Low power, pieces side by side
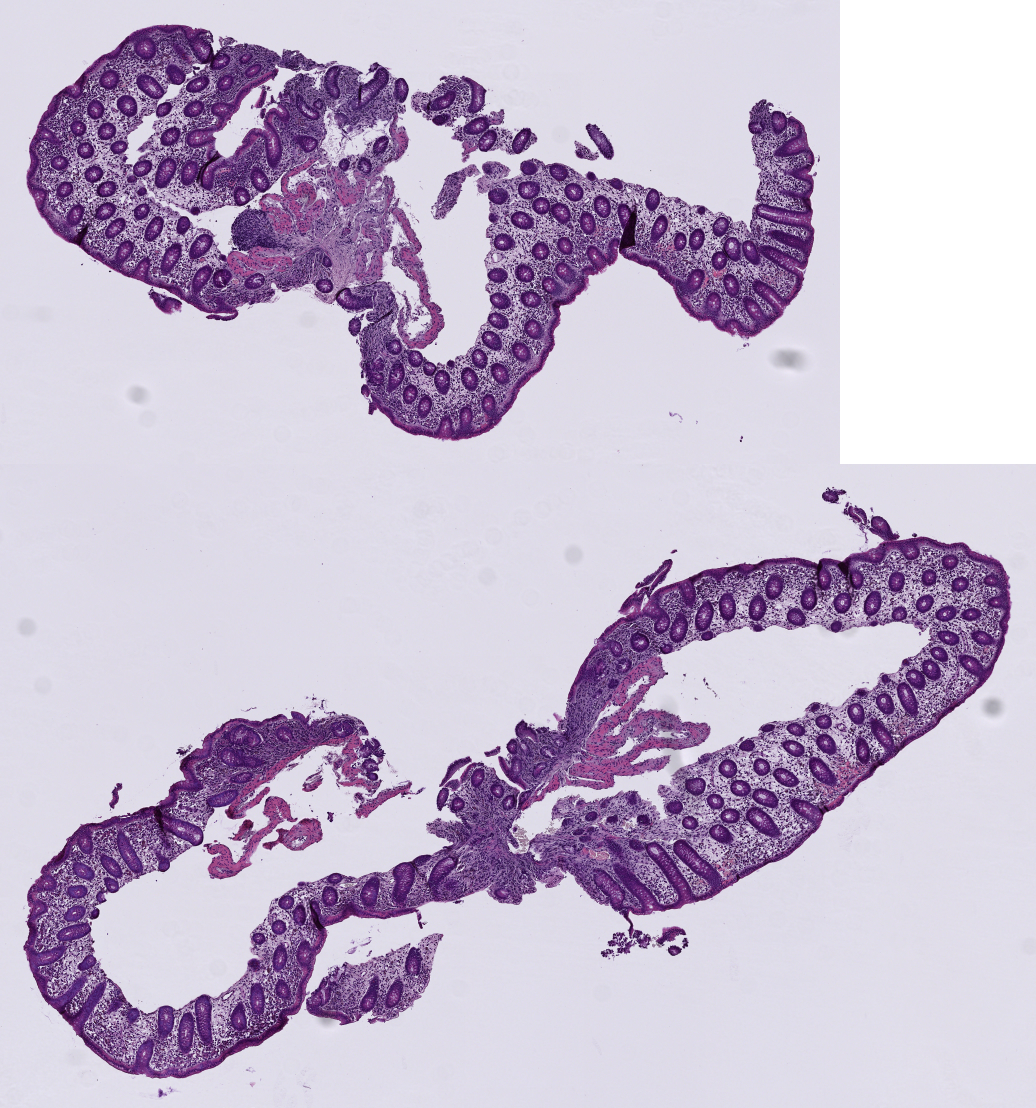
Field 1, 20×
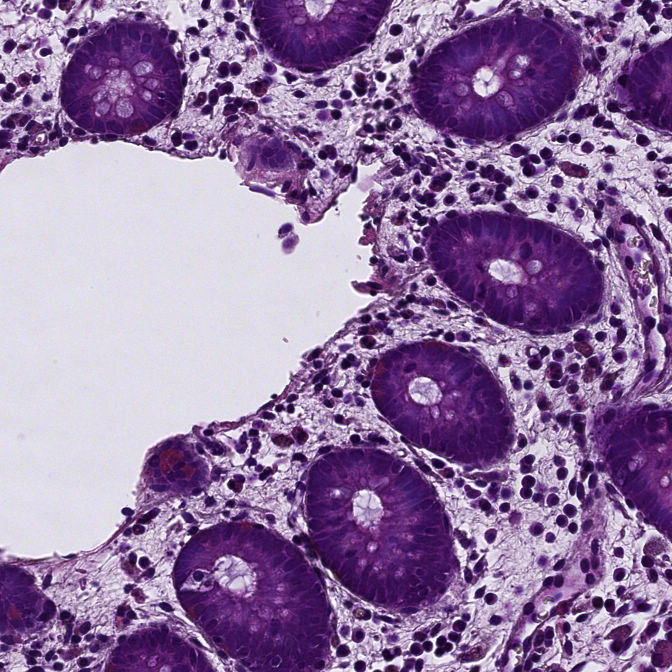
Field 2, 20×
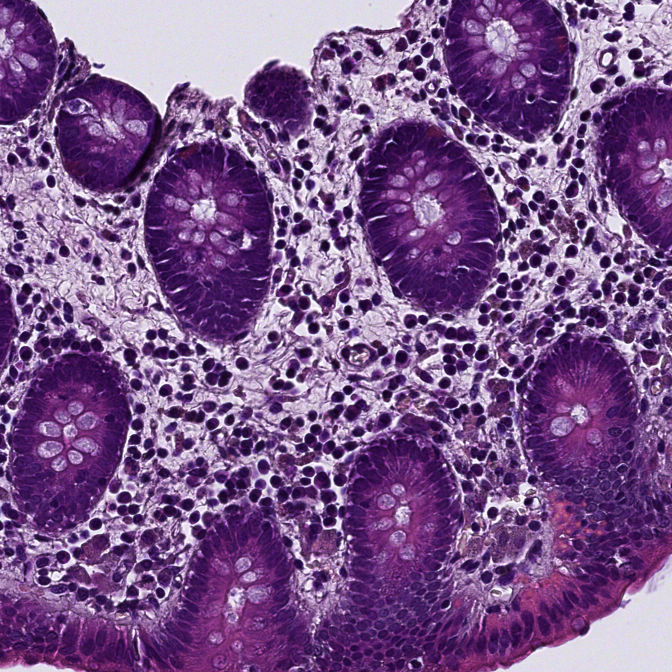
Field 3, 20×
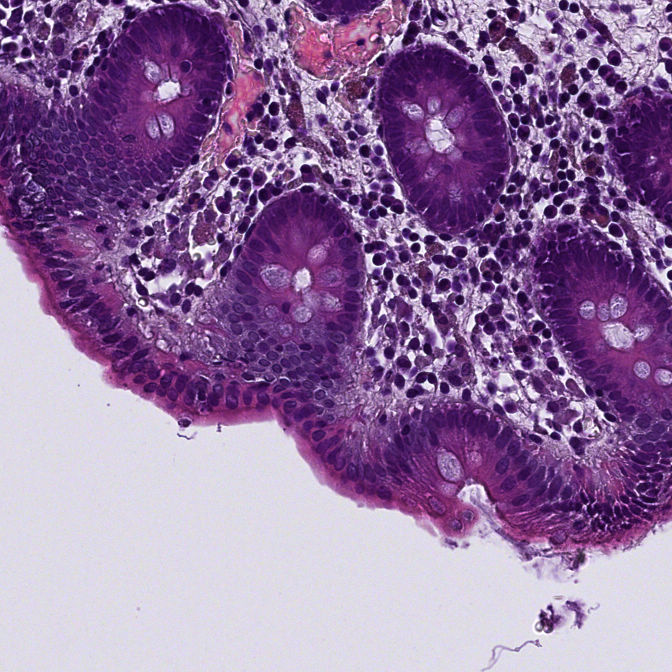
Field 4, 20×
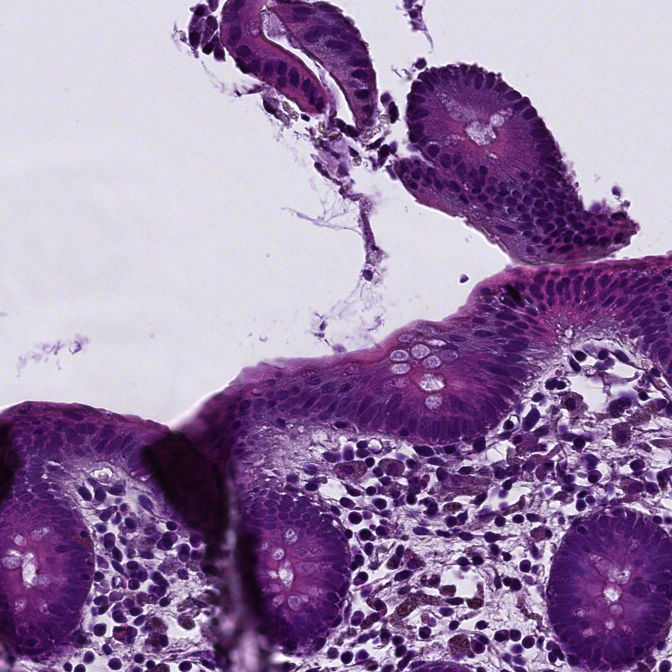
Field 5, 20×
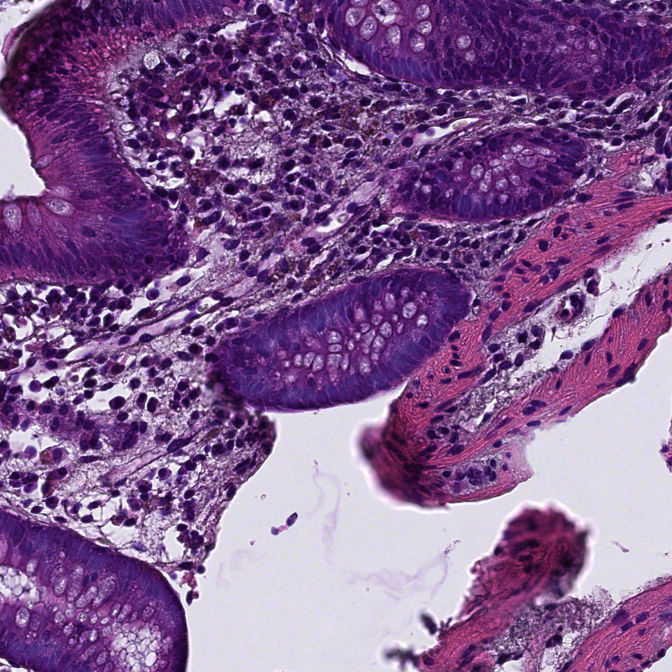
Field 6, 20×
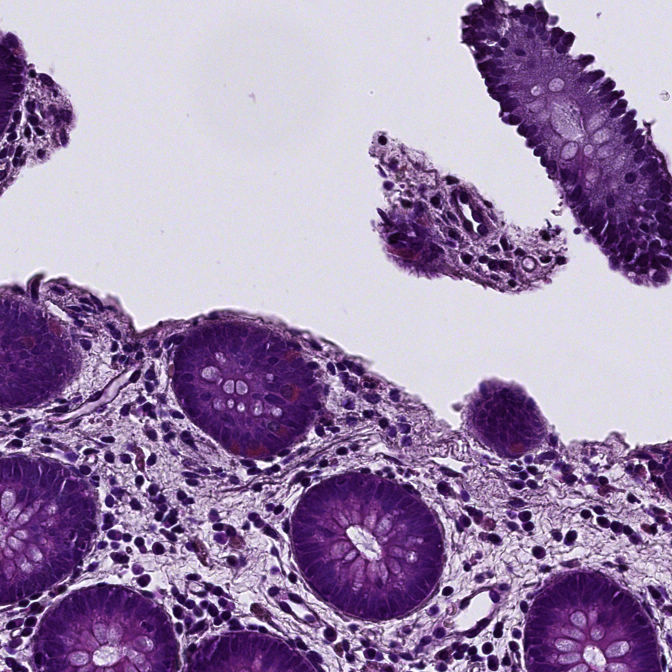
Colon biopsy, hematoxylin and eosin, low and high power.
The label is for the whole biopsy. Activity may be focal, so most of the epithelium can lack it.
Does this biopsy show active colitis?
Inactive: the epithelium is free of neutrophils.